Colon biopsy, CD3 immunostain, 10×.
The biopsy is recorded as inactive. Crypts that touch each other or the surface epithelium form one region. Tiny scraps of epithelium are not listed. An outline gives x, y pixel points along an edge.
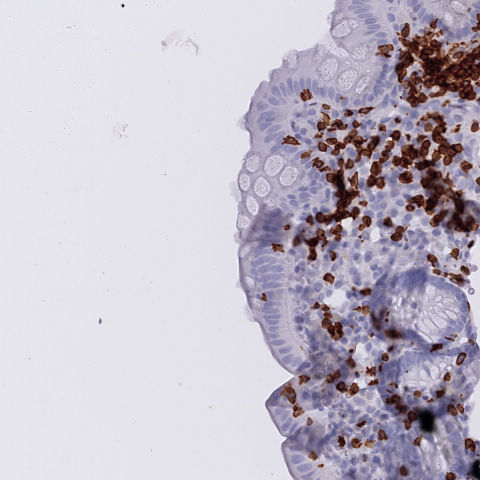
Epithelium makes up about 50% of the tissue, in 2 regions, 2 cut by the border.
Epithelium:
(479, 0) (334, 0) (328, 33) (335, 48) (318, 43) (284, 58) (254, 91) (242, 118) (249, 148) (236, 179) (238, 285) (272, 358) (292, 375) (264, 403) (284, 438) (280, 449) (292, 479) (346, 479) (319, 452) (327, 428) (310, 414) (336, 400) (333, 383) (312, 366) (289, 316) (293, 221) (326, 186) (318, 153) (292, 132) (291, 108) (318, 101) (365, 110) (384, 99) (393, 85) (395, 45) (385, 18) (390, 5) (402, 9) (422, 39) (433, 32) (462, 42) (479, 32)
(384, 273) (369, 292) (369, 321) (410, 347) (376, 373) (376, 393) (390, 410) (378, 428) (386, 478) (479, 479) (479, 440) (467, 428) (479, 345) (454, 343) (469, 318) (468, 296) (426, 266)